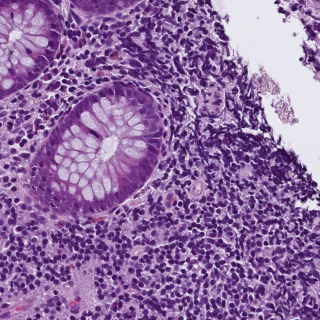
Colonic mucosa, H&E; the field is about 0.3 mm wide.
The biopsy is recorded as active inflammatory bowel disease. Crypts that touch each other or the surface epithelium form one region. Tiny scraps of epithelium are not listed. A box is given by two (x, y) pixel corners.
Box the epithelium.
(0, 0)-(63, 100)
(28, 82)-(164, 216)
(72, 0)-(140, 16)
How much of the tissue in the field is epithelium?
About 20%.